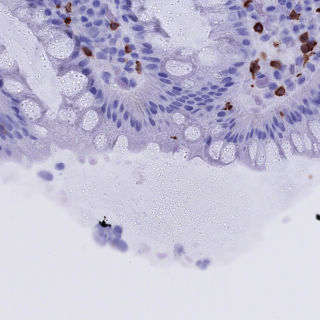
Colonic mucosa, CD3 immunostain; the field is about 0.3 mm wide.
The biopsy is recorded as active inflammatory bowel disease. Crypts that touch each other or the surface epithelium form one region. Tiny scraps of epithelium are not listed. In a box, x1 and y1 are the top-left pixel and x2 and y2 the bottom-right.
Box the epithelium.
x1=0 y1=0 x2=319 y2=172
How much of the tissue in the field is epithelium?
About 55%.